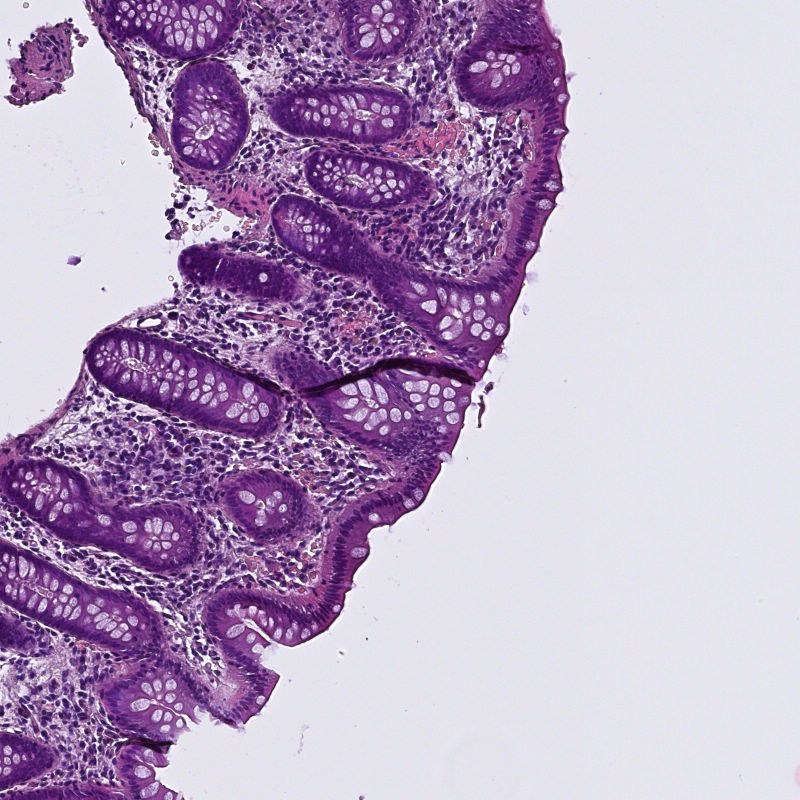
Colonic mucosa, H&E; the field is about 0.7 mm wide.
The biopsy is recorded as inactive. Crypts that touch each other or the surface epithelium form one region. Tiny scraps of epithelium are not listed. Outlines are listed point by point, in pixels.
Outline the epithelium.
(544, 0) (485, 0) (476, 34) (454, 67) (458, 89) (470, 104) (494, 112) (523, 111) (532, 128) (532, 158) (509, 209) (505, 244) (478, 276) (456, 280) (404, 264) (376, 250) (354, 226) (300, 196) (286, 195) (271, 212) (284, 246) (327, 270) (366, 281) (385, 305) (453, 358) (396, 357) (353, 373) (327, 370) (287, 349) (276, 349) (268, 359) (272, 371) (308, 402) (324, 426) (390, 460) (399, 472) (396, 482) (355, 500) (335, 521) (319, 578) (306, 593) (234, 590) (207, 603) (204, 624) (224, 656) (232, 686) (226, 694) (171, 652) (160, 616) (147, 603) (120, 590) (89, 585) (0, 539) (2, 602) (126, 660) (125, 671) (105, 686) (101, 697) (111, 720) (128, 735) (117, 765) (118, 792) (75, 784) (0, 799) (184, 799) (156, 777) (155, 769) (167, 765) (170, 748) (188, 729) (187, 721) (199, 723) (207, 713) (234, 728) (256, 716) (279, 678) (263, 665) (263, 651) (272, 644) (294, 647) (325, 632) (340, 616) (354, 575) (369, 556) (369, 533) (424, 503) (459, 439) (475, 386) (508, 336) (527, 266) (540, 249) (564, 187) (560, 158) (571, 96) (563, 49)
(105, 19) (120, 39) (189, 60) (226, 45) (240, 24) (243, 0) (109, 0)
(188, 67) (176, 80) (171, 139) (185, 164) (213, 172) (234, 159) (246, 141) (251, 119) (248, 100) (233, 74) (218, 63)
(412, 117) (401, 93) (374, 85) (304, 85) (289, 89) (268, 105) (273, 121) (291, 135) (378, 146) (399, 139)
(326, 0) (340, 21) (347, 53) (366, 64) (398, 58) (422, 18) (423, 0)
(178, 260) (182, 275) (199, 286) (223, 288) (274, 303) (291, 303) (303, 295) (302, 285) (294, 275) (280, 265) (260, 258) (231, 255) (194, 245)
(305, 165) (306, 180) (314, 192) (356, 210) (381, 212) (421, 204) (434, 189) (427, 174) (417, 168) (358, 152) (319, 150)
(86, 352) (94, 378) (117, 396) (205, 429) (258, 439) (281, 421) (281, 393) (271, 381) (170, 339) (114, 328)
(0, 465) (5, 495) (63, 540) (117, 553) (160, 574) (177, 573) (200, 558) (199, 523) (180, 506) (105, 503) (76, 470) (51, 459) (11, 457)
(222, 486) (225, 511) (259, 542) (296, 539) (304, 534) (314, 515) (301, 486) (269, 469) (243, 472)
(0, 614) (1, 646) (10, 650) (24, 651) (35, 645) (35, 638) (14, 620)
(0, 732) (0, 791) (34, 779) (56, 763) (52, 750) (38, 740)
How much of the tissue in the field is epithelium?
About 50%.